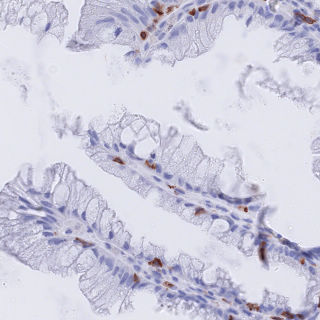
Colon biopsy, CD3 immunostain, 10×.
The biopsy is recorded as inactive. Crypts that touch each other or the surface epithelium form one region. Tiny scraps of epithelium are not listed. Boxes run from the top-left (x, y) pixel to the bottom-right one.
Epithelium makes up about 85% of the tissue, in 3 regions, 3 cut by the border.
Epithelium:
(0, 112) to (319, 319)
(0, 0) to (69, 44)
(66, 0) to (319, 67)